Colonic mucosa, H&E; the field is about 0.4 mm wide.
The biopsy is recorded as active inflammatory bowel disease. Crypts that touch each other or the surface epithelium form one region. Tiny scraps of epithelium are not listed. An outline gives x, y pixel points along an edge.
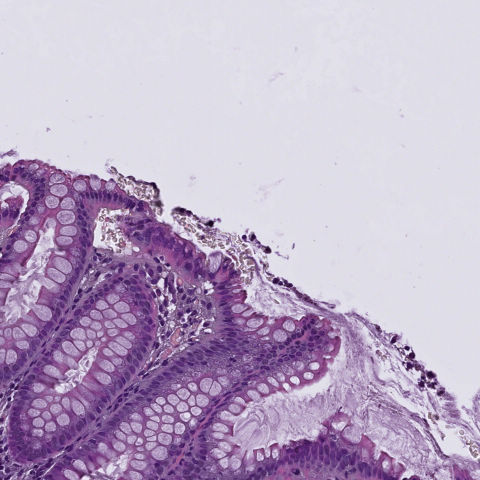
Epithelium:
0,166 0,232 11,230 0,257 0,392 68,306 102,213 112,213 136,251 166,259 192,285 209,286 215,308 209,331 43,479 160,479 190,443 171,479 423,479 408,476 365,434 353,438 356,424 342,407 314,437 258,448 232,442 235,426 227,415 238,417 256,399 300,391 325,376 342,346 344,318 329,311 261,313 230,258 203,251 112,180 71,176 37,159
136,270 120,270 103,282 33,363 9,414 7,444 17,461 61,450 97,420 149,358 158,314
Epithelium makes up about 65% of the tissue, in 2 regions, 1 cut by the border.